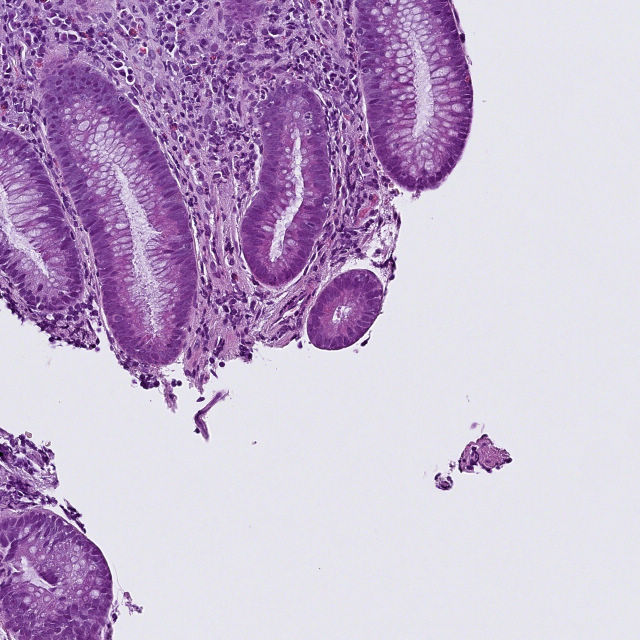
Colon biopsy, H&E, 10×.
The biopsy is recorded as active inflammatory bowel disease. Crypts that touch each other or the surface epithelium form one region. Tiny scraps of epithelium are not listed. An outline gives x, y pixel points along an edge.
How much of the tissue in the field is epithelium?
About 50%.
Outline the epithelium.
54,58 41,74 47,141 90,237 107,323 128,355 167,366 187,344 198,291 183,196 149,126 116,87 86,65; excluding 119,170 127,179 132,193 145,213 147,222 154,231 151,244 146,253 150,271 158,284 157,303 160,309 155,314 152,312 148,296 144,291 138,289 140,281 136,270 136,245 131,219 123,200 123,187 119,180
221,0 225,10 225,20 230,24 245,23 248,19 255,18 262,12 262,0
299,81 276,88 261,108 258,192 241,227 247,264 272,287 302,271 334,198 322,106
356,0 355,36 376,154 400,186 433,189 461,159 474,113 452,2
0,128 0,269 29,306 52,313 83,293 81,256 40,159
368,270 345,272 318,296 309,314 307,334 320,349 337,351 350,347 368,332 380,314 384,292 378,278
0,515 0,545 7,550 0,587 5,628 16,639 102,639 114,596 100,549 53,512